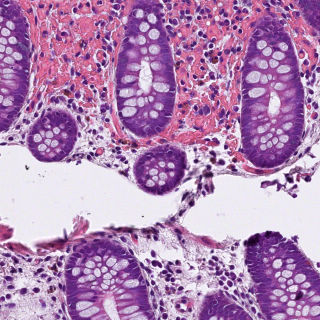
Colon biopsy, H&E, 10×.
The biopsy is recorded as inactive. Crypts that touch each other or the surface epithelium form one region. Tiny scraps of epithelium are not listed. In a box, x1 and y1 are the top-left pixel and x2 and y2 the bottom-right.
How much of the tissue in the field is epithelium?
About 40%.
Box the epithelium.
x1=0 y1=0 x2=32 y2=133
x1=27 y1=110 x2=79 y2=163
x1=114 y1=0 x2=178 y2=138
x1=239 y1=14 x2=306 y2=170
x1=292 y1=0 x2=319 y2=31
x1=64 y1=239 x2=156 y2=319
x1=134 y1=145 x2=188 y2=196
x1=245 y1=231 x2=319 y2=319
x1=198 y1=293 x2=252 y2=319